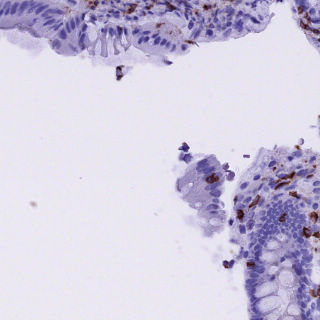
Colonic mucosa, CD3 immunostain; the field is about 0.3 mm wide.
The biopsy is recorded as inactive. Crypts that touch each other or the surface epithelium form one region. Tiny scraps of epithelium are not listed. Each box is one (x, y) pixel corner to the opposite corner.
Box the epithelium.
(0, 0) to (188, 61)
(293, 0) to (319, 27)
(178, 157) to (225, 236)
(246, 199) to (313, 319)
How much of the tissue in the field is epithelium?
About 45%.